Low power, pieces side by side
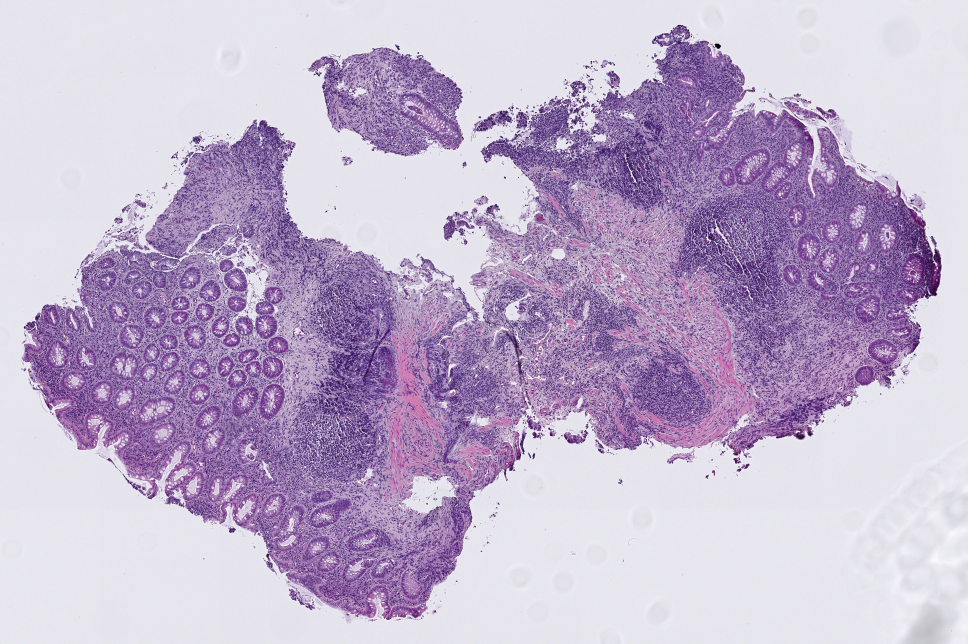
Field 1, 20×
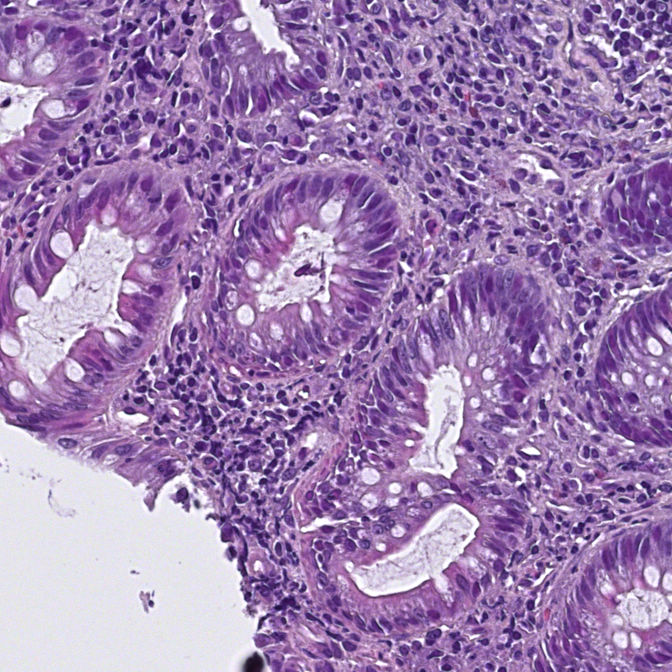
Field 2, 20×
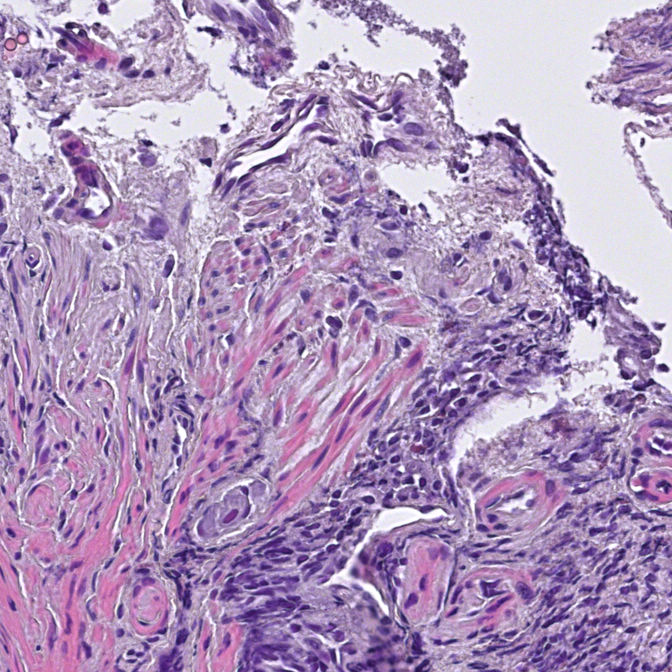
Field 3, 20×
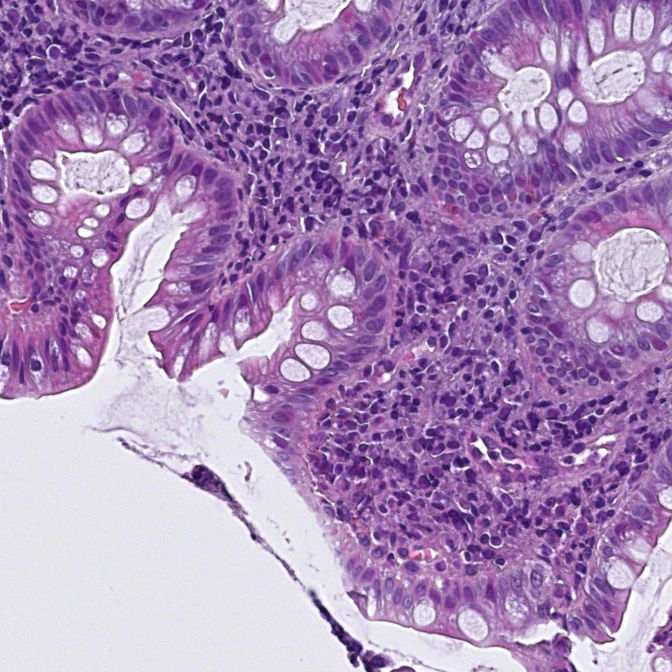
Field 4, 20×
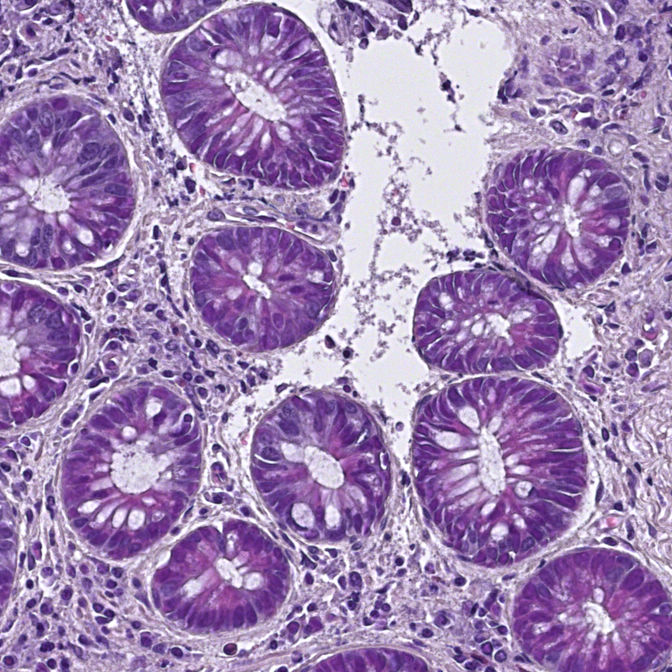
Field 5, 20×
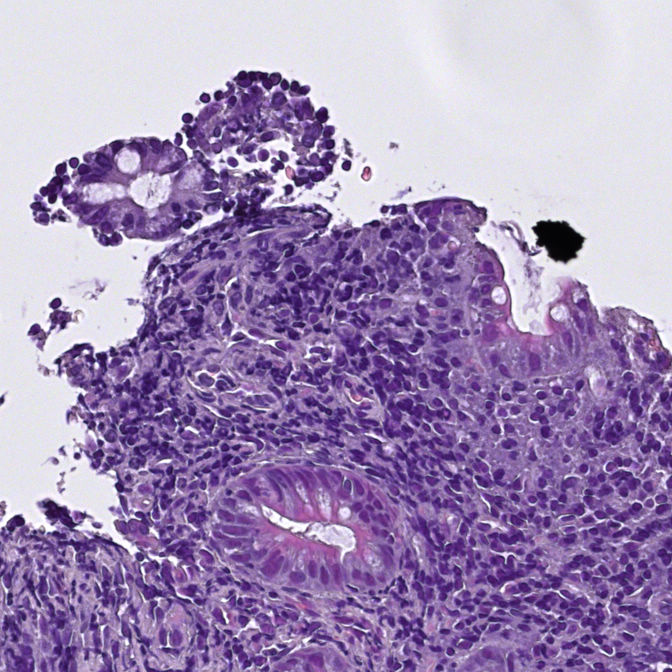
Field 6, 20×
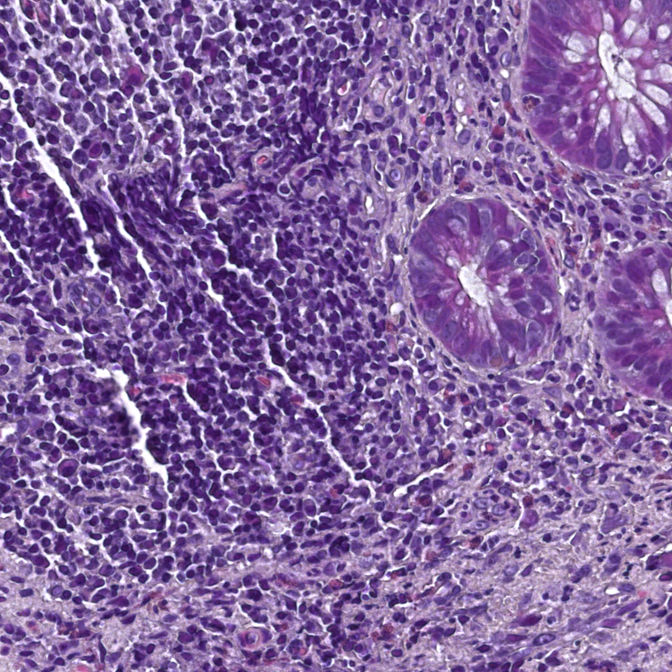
Colon biopsy, hematoxylin and eosin, low and high power.
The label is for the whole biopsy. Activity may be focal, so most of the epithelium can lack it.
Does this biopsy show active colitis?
Active colitis: neutrophils are present within the epithelium.